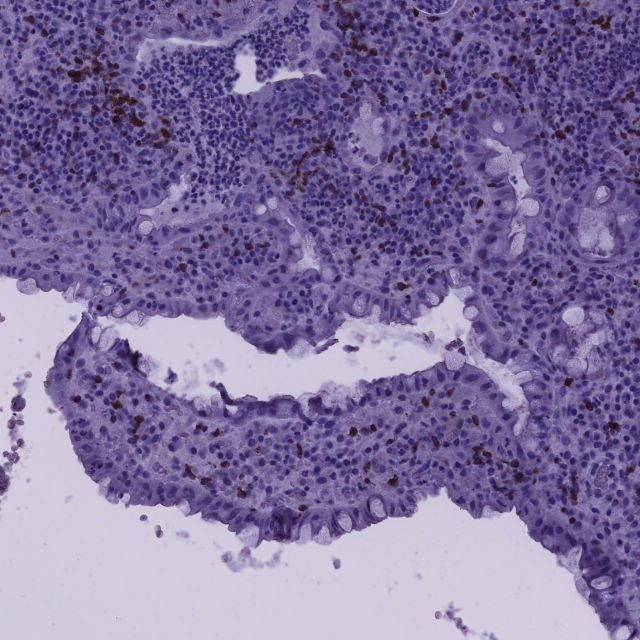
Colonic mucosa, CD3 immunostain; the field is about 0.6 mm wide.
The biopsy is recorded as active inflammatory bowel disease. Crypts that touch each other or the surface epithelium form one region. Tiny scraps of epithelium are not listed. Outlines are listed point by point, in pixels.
Epithelium makes up about 35% of the tissue, in 7 regions, 4 cut by the border.
Epithelium:
4,0 0,0 0,56 11,34 11,20
171,27 160,23 149,22 143,24 127,36 122,51 122,61 117,71 117,81 121,85 127,85 131,80 132,73 136,66 136,56 140,45 151,37 156,37 162,40 173,39 175,37 175,31
285,41 276,58 282,68 321,73 331,89 336,92 343,89 341,48 331,34 316,30
361,97 344,118 339,145 349,160 369,167 381,167 391,155 391,120 377,100 369,96
405,1 418,15 434,22 444,22 455,18 465,8 469,0
472,106 462,138 486,191 487,220 475,251 484,269 520,264 556,232 585,264 612,264 639,247 639,197 630,187 601,176 575,185 562,182 556,191 539,125 527,110 506,96
0,262 0,279 14,280 19,293 56,292 84,307 79,323 56,349 45,390 65,422 87,475 110,503 180,507 188,516 224,525 242,543 258,549 271,542 328,545 388,519 408,518 420,503 444,493 474,520 514,513 530,537 573,577 577,592 590,595 610,639 639,639 639,621 630,603 631,594 623,589 622,570 613,551 553,512 531,482 506,491 473,492 458,483 454,470 443,467 414,474 391,487 370,490 354,504 263,511 190,482 142,477 115,461 102,441 100,427 72,389 73,364 86,350 138,367 139,358 122,338 119,325 143,328 156,317 220,317 229,330 263,353 303,356 349,321 411,325 452,295 462,304 462,315 469,323 467,344 494,362 502,372 500,377 466,356 446,353 435,364 411,373 361,379 352,386 327,384 305,402 288,395 268,400 248,395 236,398 222,386 208,396 184,395 182,401 204,420 241,426 257,418 319,415 344,419 385,401 409,399 452,384 488,409 502,425 517,458 532,468 539,466 550,450 553,378 591,383 611,374 616,329 604,304 585,297 569,300 558,308 551,328 535,348 510,342 489,316 477,271 454,246 440,239 432,241 431,274 407,293 385,295 343,281 324,234 282,184 265,173 251,179 230,208 207,211 190,223 161,221 146,210 166,200 196,159 187,148 179,151 171,167 158,178 127,192 95,199 74,216 103,236 161,247 208,224 237,221 259,227 273,239 279,252 256,287 213,300 162,298 136,293 104,274 79,269 38,271; excluding 333,290 325,309 313,322 285,325 278,319 272,298 278,294 305,291 320,283